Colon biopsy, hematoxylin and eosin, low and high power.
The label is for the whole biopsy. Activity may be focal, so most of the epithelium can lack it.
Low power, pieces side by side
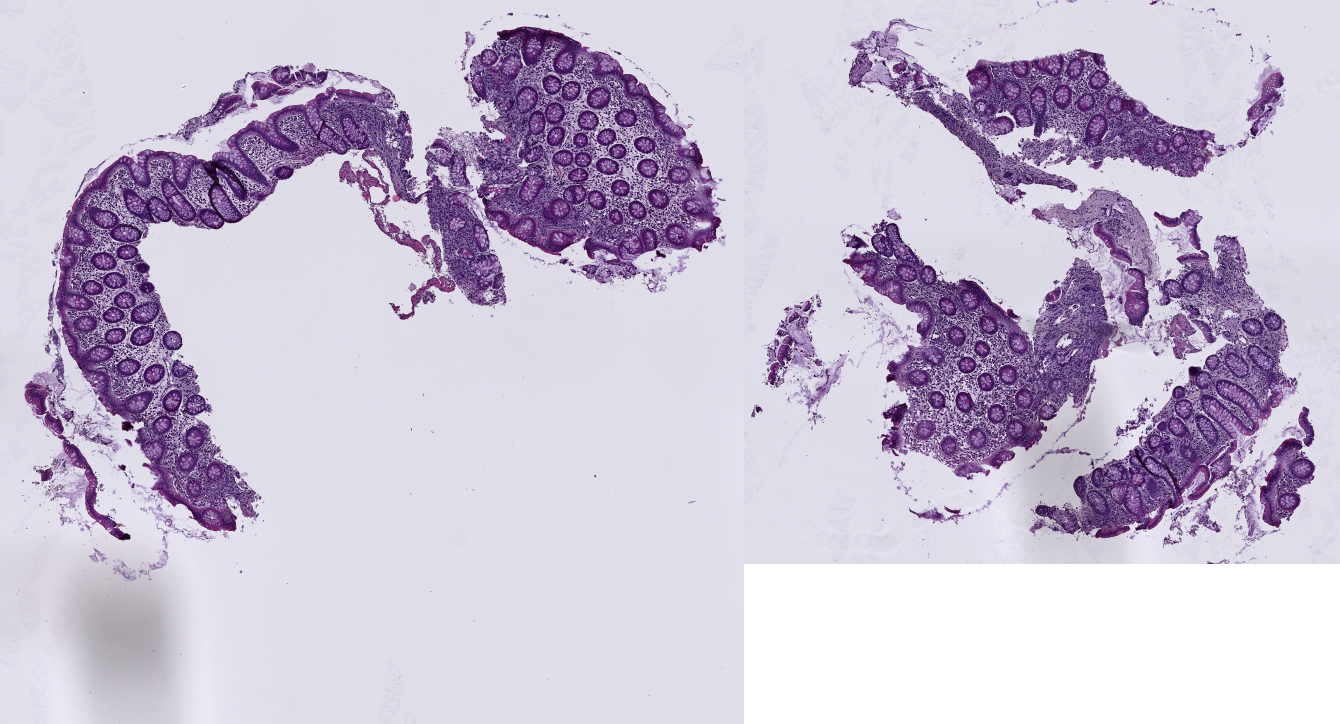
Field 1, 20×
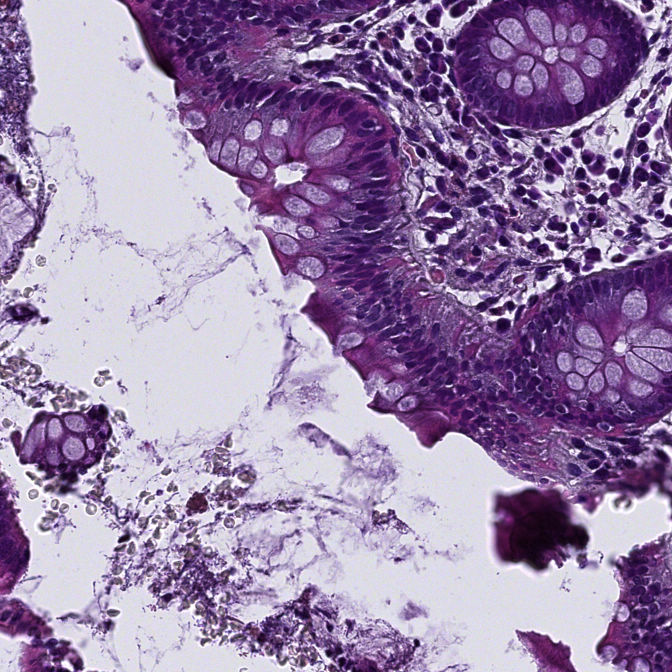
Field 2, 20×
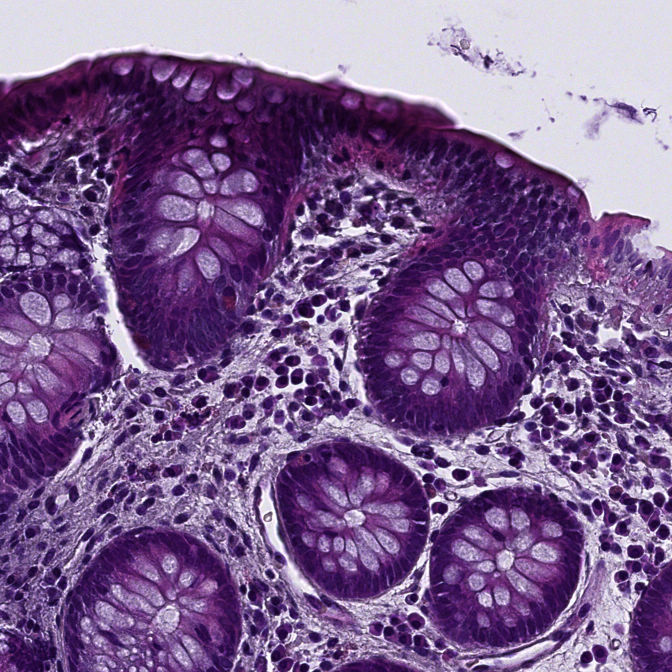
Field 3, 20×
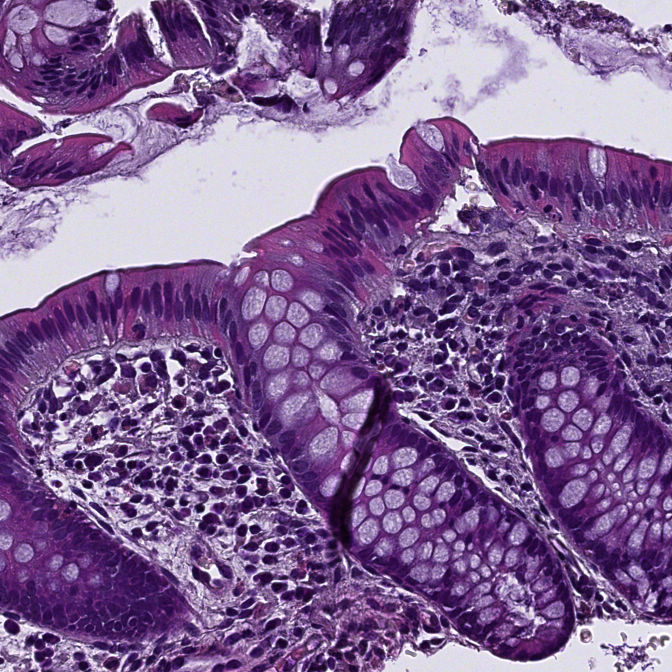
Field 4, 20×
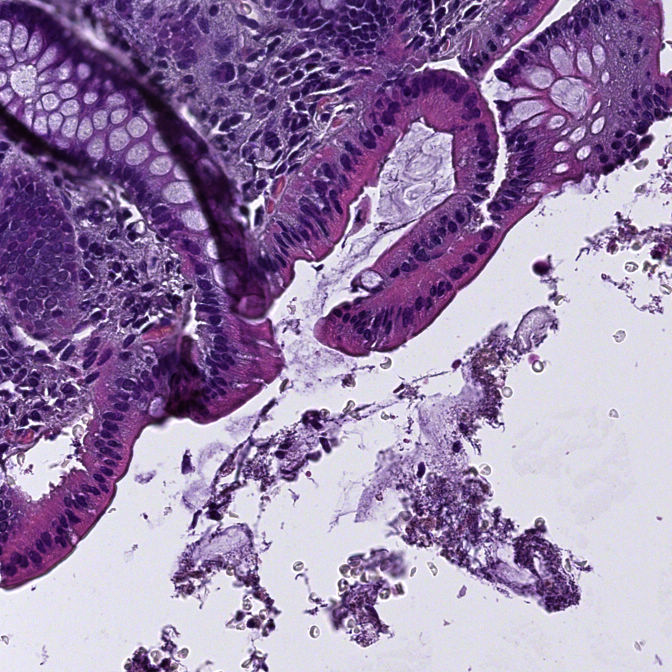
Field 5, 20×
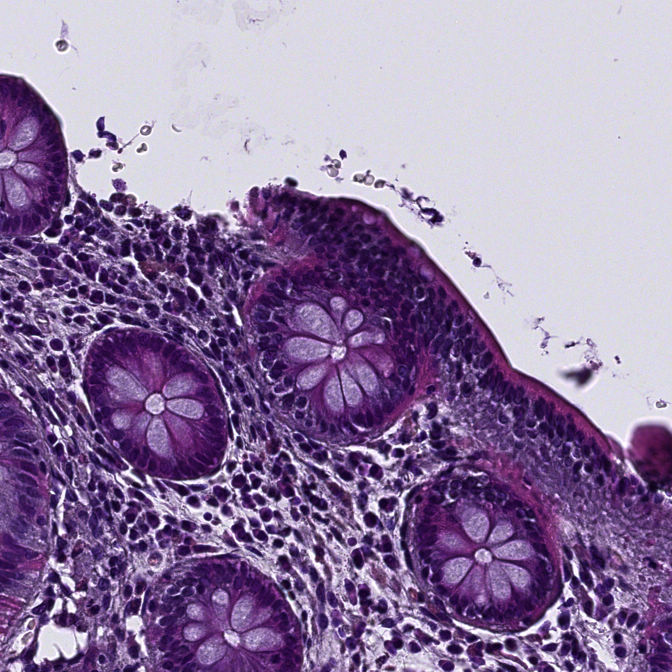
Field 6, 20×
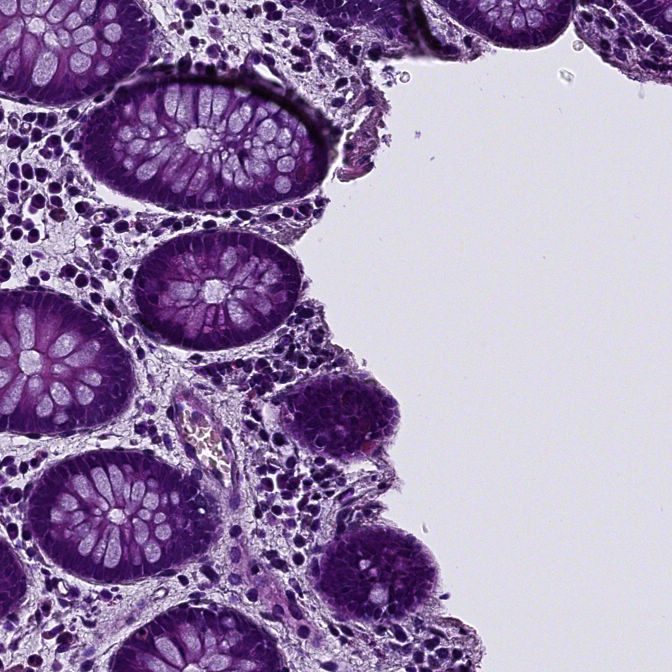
No active colitis: no neutrophils within the epithelium.